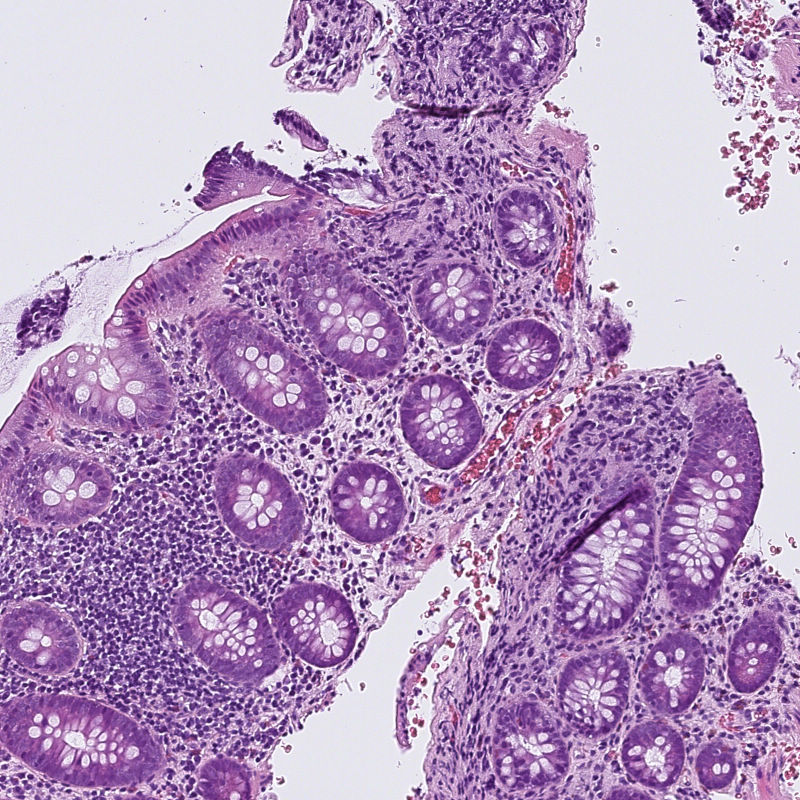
Colon biopsy, H&E, 10×.
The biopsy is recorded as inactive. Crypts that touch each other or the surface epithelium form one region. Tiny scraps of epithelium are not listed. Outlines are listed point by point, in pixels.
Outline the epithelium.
274,116 275,123 282,125 289,136 298,139 304,149 323,152 327,148 328,138 321,135 300,114 290,110 279,110
544,20 514,26 499,45 496,68 508,84 520,89 533,85 561,63 562,33
694,0 701,20 719,33 732,29 735,19 734,10 724,0
386,178 368,169 316,171 309,162 306,173 296,178 255,159 239,143 215,153 194,198 200,209 208,212 265,192 276,198 236,213 140,275 105,323 101,345 72,345 38,368 0,430 0,492 41,525 75,525 106,506 112,486 105,470 46,442 45,433 55,420 130,433 161,428 174,399 150,326 159,316 190,305 238,253 282,259 298,317 329,359 371,381 395,369 406,350 401,322 372,288 313,237 319,205 343,202 334,189 357,191 383,204 391,198
519,187 503,196 495,211 495,227 508,260 530,269 545,261 557,246 557,216 540,195
63,301 50,296 36,300 21,318 17,329 19,341 26,346 37,346 57,337 59,322 66,312
209,310 200,323 207,365 227,391 284,434 303,436 318,428 329,402 315,373 236,309
435,374 422,378 407,391 401,402 400,426 420,458 446,471 462,464 476,450 485,429 466,387 453,377
462,260 434,264 418,279 413,290 414,306 423,324 436,337 455,346 482,329 494,301 487,275
533,319 521,319 503,327 487,355 487,368 497,383 520,393 550,376 561,356 555,332
622,319 607,321 599,332 606,357 613,362 629,350 633,337 632,326
225,460 215,480 215,497 232,532 262,549 289,548 302,533 304,514 286,477 258,458
358,461 344,467 333,481 331,511 348,536 374,545 398,532 407,511 406,500 392,473 380,465
645,482 631,483 563,551 554,620 578,640 615,634 640,606 656,538 656,496
719,388 703,388 695,398 694,434 660,527 665,595 684,614 708,609 720,596 763,487 752,415 743,401
5,616 0,637 16,661 50,675 67,671 75,664 81,644 76,631 59,612 39,603 29,603
188,585 174,611 184,644 206,666 236,681 258,684 272,675 281,652 265,614 216,582
290,588 278,599 273,614 281,638 295,654 319,668 344,662 360,632 351,603 326,584 303,583
688,632 667,634 651,649 640,672 646,703 670,716 695,701 705,678 704,650 698,638
767,612 754,614 735,635 728,652 728,678 744,694 754,693 771,678 783,651 777,622
0,712 0,741 16,758 77,788 141,783 165,758 147,730 85,698 31,695
201,770 199,786 204,799 251,799 254,789 252,776 242,764 232,759 218,758
524,699 502,707 493,726 494,770 500,782 514,791 557,784 571,769 568,746 555,722 539,705
616,650 572,659 558,682 560,714 585,737 595,739 612,731 628,703 631,671
649,721 628,735 622,744 621,760 636,780 662,791 673,785 683,772 686,748 673,727
719,738 710,741 702,749 695,764 701,785 710,791 721,791 730,786 738,772 734,752
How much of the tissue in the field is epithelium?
About 35%.